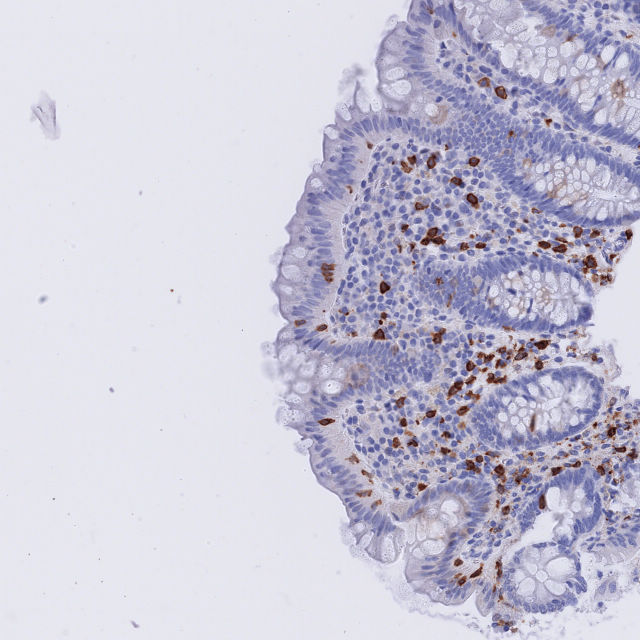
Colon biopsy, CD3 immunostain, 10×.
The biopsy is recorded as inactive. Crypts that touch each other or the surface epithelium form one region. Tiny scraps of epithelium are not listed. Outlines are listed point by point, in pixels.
Epithelium:
(410, 0) (405, 19) (378, 46) (379, 101) (372, 104) (358, 82) (346, 107) (334, 113) (322, 133) (322, 159) (285, 227) (288, 241) (271, 285) (285, 322) (273, 354) (286, 386) (285, 426) (300, 436) (296, 449) (308, 456) (320, 485) (342, 503) (353, 547) (382, 566) (402, 552) (413, 598) (455, 607) (473, 595) (479, 614) (500, 627) (509, 614) (577, 607) (592, 579) (598, 601) (621, 597) (620, 575) (609, 568) (639, 553) (639, 505) (619, 530) (585, 547) (593, 571) (584, 576) (577, 546) (601, 524) (604, 500) (587, 470) (556, 474) (518, 518) (521, 538) (549, 512) (556, 523) (552, 537) (517, 549) (490, 577) (466, 572) (459, 560) (492, 511) (495, 490) (488, 479) (444, 482) (406, 503) (381, 499) (340, 424) (342, 413) (356, 401) (430, 384) (442, 359) (429, 348) (410, 351) (386, 339) (331, 334) (325, 313) (341, 274) (342, 215) (371, 152) (387, 139) (464, 152) (535, 212) (564, 225) (633, 225) (639, 220) (639, 169) (498, 107) (444, 74) (436, 46) (459, 41) (582, 131) (638, 152) (639, 49) (549, 0)
(595, 298) (588, 279) (571, 266) (523, 253) (464, 265) (428, 262) (414, 281) (429, 304) (512, 333) (580, 329)
(604, 385) (582, 367) (539, 369) (494, 389) (474, 408) (471, 423) (479, 439) (498, 449) (562, 442) (595, 420)
(639, 461) (628, 462) (624, 467) (621, 486) (623, 491) (631, 498) (634, 498) (638, 491)
Epithelium makes up about 60% of the tissue, in 4 regions, 2 cut by the border.